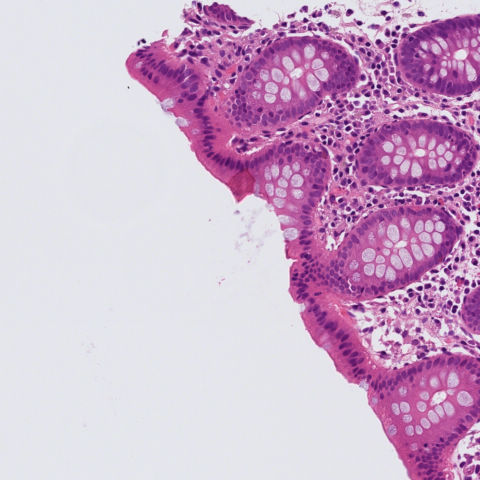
Colon biopsy, H&E, 10×.
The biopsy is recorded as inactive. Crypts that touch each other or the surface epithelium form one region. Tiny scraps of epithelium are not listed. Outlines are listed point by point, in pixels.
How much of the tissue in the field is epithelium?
About 60%.
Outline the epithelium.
135,51 127,69 176,118 201,164 240,198 261,198 279,218 291,260 290,293 304,325 337,370 365,391 409,477 455,479 454,452 479,421 479,363 447,353 388,368 369,353 337,304 378,298 419,281 445,260 461,228 443,209 396,206 367,217 328,249 317,229 318,206 332,172 325,150 275,142 243,155 231,146 235,134 285,126 326,97 352,90 360,82 357,59 332,41 289,37 269,46 233,88 225,89 157,44
204,8 207,16 223,24 245,27 251,23 249,18 238,14 227,4 213,2
358,161 359,175 376,186 443,187 473,170 479,149 472,137 450,124 404,119 384,125 366,142
479,15 439,20 412,34 400,48 399,66 406,79 427,93 452,98 478,90
479,287 467,300 462,312 464,323 479,335